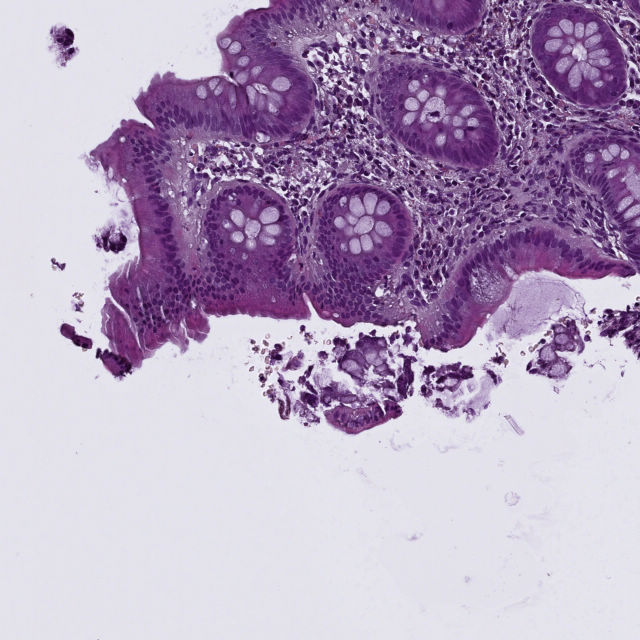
Colon biopsy, H&E, 10×.
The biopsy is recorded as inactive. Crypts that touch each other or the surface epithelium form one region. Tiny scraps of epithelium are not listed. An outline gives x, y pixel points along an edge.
Epithelium:
485,0 269,0 236,17 218,37 220,74 193,80 157,75 136,100 144,120 123,119 90,152 125,191 138,259 109,285 102,311 109,348 98,349 97,359 122,377 165,343 202,339 211,316 302,321 314,312 345,327 407,320 409,311 388,293 388,276 403,258 413,226 393,195 374,185 339,187 316,212 314,254 297,258 295,225 284,200 253,183 229,182 207,201 201,228 189,237 183,201 192,150 213,140 275,142 299,134 313,111 315,87 293,41 323,33 353,2 368,1 421,29 455,36 479,22
380,61 376,67 380,119 391,138 424,157 479,169 495,159 500,144 497,126 472,85 417,61 398,57
552,5 540,15 531,37 532,51 555,88 588,107 611,105 625,92 628,82 625,55 614,33 590,9 569,3
631,269 621,261 608,259 582,237 548,226 529,226 468,254 433,310 416,325 419,343 428,350 438,351 468,343 508,299 519,278 529,272 550,271 573,280 627,277
585,133 569,152 570,165 617,224 621,248 639,272 639,141 617,131
376,336 362,337 343,354 338,367 360,385 367,381 369,374 375,375 377,380 372,385 383,392 382,398 354,394 334,385 323,392 324,415 328,422 351,435 381,425 400,410 391,396 395,385 390,380 393,370 389,364 389,350 385,341
Epithelium makes up about 50% of the tissue, in 6 regions, 2 cut by the border.